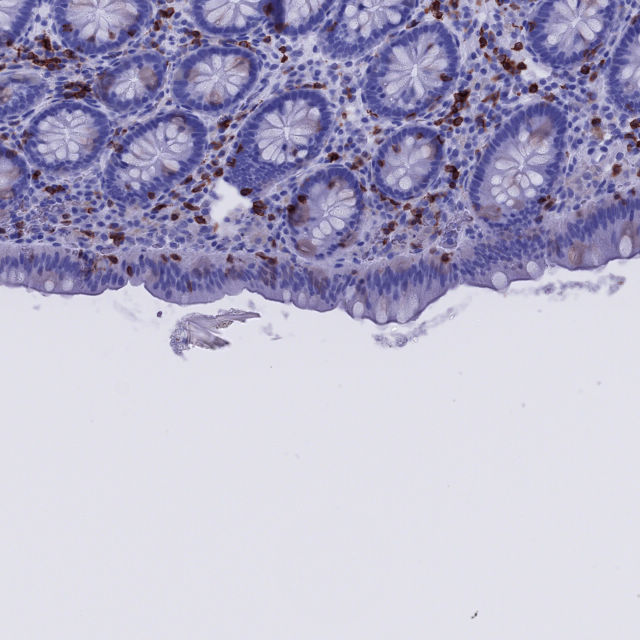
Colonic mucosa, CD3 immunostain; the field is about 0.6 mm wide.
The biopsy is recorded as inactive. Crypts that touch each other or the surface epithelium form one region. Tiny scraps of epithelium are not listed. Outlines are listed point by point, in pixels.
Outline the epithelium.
(639, 189) (563, 218) (542, 219) (562, 173) (567, 120) (555, 106) (537, 102) (517, 112) (485, 145) (468, 187) (471, 209) (485, 232) (453, 254) (329, 270) (266, 255) (187, 260) (174, 254) (132, 253) (81, 261) (49, 247) (0, 244) (0, 285) (63, 297) (141, 286) (177, 306) (248, 292) (319, 313) (339, 309) (380, 327) (404, 326) (462, 286) (504, 293) (513, 283) (538, 280) (551, 268) (596, 271) (611, 262) (639, 259)
(45, 82) (29, 73) (1, 78) (0, 120) (22, 113) (37, 104) (46, 93)
(38, 0) (0, 0) (0, 49) (11, 45) (22, 33) (33, 15)
(103, 113) (74, 101) (48, 107) (33, 119) (24, 135) (28, 155) (37, 167) (56, 175) (88, 168) (102, 153) (109, 135)
(53, 8) (63, 42) (86, 55) (122, 47) (141, 31) (151, 12) (148, 0) (56, 0)
(162, 58) (155, 53) (146, 52) (122, 60) (101, 74) (96, 86) (98, 96) (108, 107) (119, 112) (143, 107) (157, 95) (163, 85) (165, 65)
(203, 124) (184, 112) (171, 111) (137, 126) (120, 142) (106, 165) (104, 187) (108, 195) (129, 207) (139, 207) (184, 178) (203, 157)
(247, 49) (210, 47) (188, 57) (173, 83) (176, 100) (205, 114) (216, 114) (238, 103) (258, 77) (257, 59)
(191, 14) (210, 34) (247, 33) (270, 16) (281, 34) (304, 36) (335, 4) (316, 41) (331, 58) (363, 55) (401, 27) (415, 0) (192, 0)
(321, 94) (309, 89) (283, 93) (246, 122) (227, 171) (229, 183) (241, 194) (266, 191) (318, 154) (332, 128) (332, 113)
(444, 25) (423, 24) (381, 50) (366, 73) (363, 88) (365, 103) (372, 112) (386, 119) (410, 118) (434, 107) (447, 95) (457, 75) (459, 52)
(431, 128) (403, 128) (380, 146) (373, 163) (373, 176) (384, 193) (398, 200) (409, 200) (426, 190) (438, 175) (444, 159) (444, 145)
(527, 38) (543, 63) (574, 66) (603, 45) (615, 23) (617, 0) (546, 0) (529, 21)
(639, 16) (626, 28) (606, 75) (608, 96) (628, 115) (639, 114)
(0, 146) (0, 216) (21, 197) (28, 184) (26, 164) (15, 152)
(343, 167) (325, 168) (307, 177) (288, 206) (290, 240) (305, 258) (332, 257) (350, 244) (364, 222) (367, 200) (358, 179)
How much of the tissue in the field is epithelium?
About 55%.